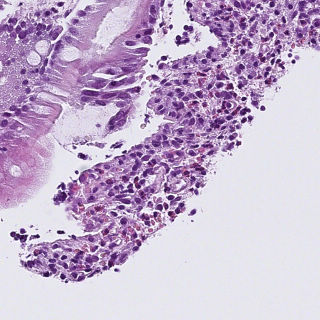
Colon biopsy, H&E, 10×.
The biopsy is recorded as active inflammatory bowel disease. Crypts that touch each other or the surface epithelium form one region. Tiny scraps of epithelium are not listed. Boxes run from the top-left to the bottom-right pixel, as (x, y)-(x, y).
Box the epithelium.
(0, 0)-(166, 206)
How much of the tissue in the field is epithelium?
About 30%.